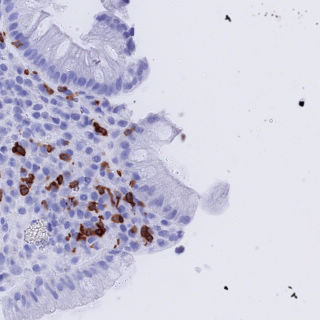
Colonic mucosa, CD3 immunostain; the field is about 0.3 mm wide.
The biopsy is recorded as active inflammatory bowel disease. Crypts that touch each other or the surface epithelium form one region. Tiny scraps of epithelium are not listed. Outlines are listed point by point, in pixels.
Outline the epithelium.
1,0 2,23 12,47 52,84 115,98 133,92 147,79 149,61 133,57 135,29 122,18 131,0 102,0 104,9 94,16 81,44 50,20 44,31 38,29 51,17 46,8 55,0
148,115 124,133 118,143 116,158 122,164 131,186 166,219 178,225 188,225 197,209 193,191 172,175 153,153 155,145 171,143 179,135 179,129 165,115
134,256 125,250 107,248 82,267 50,272 28,281 3,298 3,317 40,319 56,311 74,310 94,303 131,268
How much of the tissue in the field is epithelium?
About 40%.